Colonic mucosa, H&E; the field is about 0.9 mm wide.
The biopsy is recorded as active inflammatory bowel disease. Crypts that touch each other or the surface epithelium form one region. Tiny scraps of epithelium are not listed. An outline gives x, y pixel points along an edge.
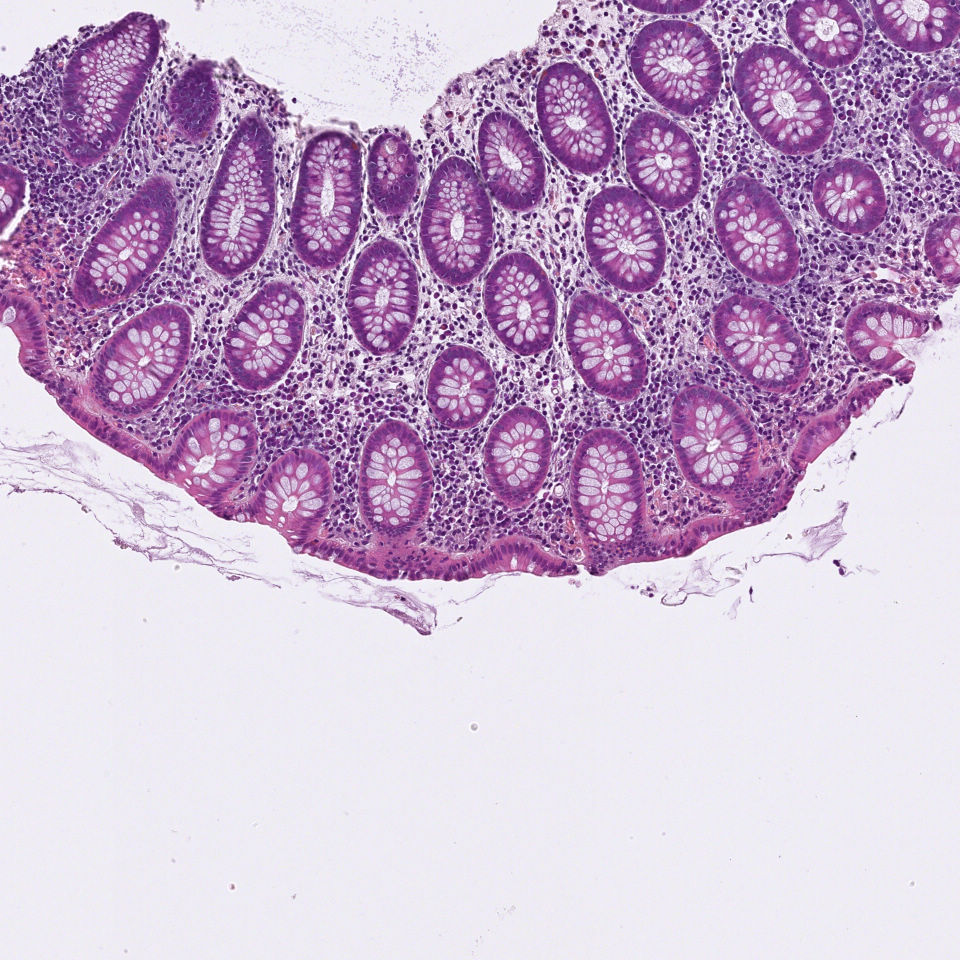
Epithelium makes up about 50% of the tissue, in 28 regions, 7 cut by the border.
Epithelium:
(149, 14) (129, 14) (88, 39) (67, 65) (60, 119) (64, 148) (79, 163) (91, 164) (109, 153) (142, 93) (162, 38) (159, 24)
(206, 62) (200, 62) (187, 70) (172, 89) (169, 98) (172, 122) (185, 137) (193, 141) (202, 140) (211, 131) (221, 109) (220, 92) (212, 69)
(256, 115) (241, 122) (226, 146) (201, 218) (205, 261) (227, 277) (260, 259) (277, 210) (275, 142)
(504, 111) (491, 113) (479, 128) (481, 174) (468, 161) (453, 157) (437, 169) (429, 183) (420, 222) (422, 249) (433, 271) (451, 285) (471, 281) (491, 255) (494, 219) (489, 196) (508, 209) (524, 212) (535, 207) (545, 191) (547, 171) (541, 151) (524, 125)
(560, 62) (536, 86) (538, 123) (551, 153) (569, 169) (592, 174) (613, 156) (614, 126) (591, 76) (576, 64)
(653, 112) (640, 115) (625, 140) (627, 170) (638, 191) (604, 190) (592, 201) (584, 226) (597, 272) (634, 293) (656, 284) (667, 258) (663, 227) (649, 201) (677, 209) (693, 199) (702, 180) (702, 161) (690, 135)
(625, 0) (641, 10) (656, 14) (692, 12) (707, 0)
(646, 26) (630, 50) (631, 68) (644, 90) (685, 116) (705, 110) (723, 81) (715, 44) (700, 27) (685, 21) (662, 20)
(754, 44) (739, 60) (734, 77) (745, 115) (762, 138) (781, 152) (804, 154) (819, 148) (834, 123) (827, 94) (794, 54) (778, 46); excluding (779, 92) (786, 92) (793, 98) (796, 111) (794, 115) (790, 118) (783, 117) (774, 106) (774, 98)
(795, 2) (786, 17) (790, 39) (805, 56) (833, 68) (850, 63) (861, 51) (864, 29) (860, 16) (847, 0); excluding (823, 18) (828, 18) (833, 20) (837, 24) (839, 29) (838, 34) (832, 39) (827, 41) (821, 39) (816, 33) (816, 24) (819, 20)
(870, 0) (881, 31) (904, 49) (917, 53) (947, 47) (959, 32) (958, 0) (922, 0) (928, 5) (928, 13) (919, 21) (904, 11) (905, 0)
(933, 83) (912, 98) (908, 123) (918, 142) (959, 175) (959, 89)
(9, 165) (0, 167) (0, 234) (21, 208) (26, 191) (23, 174)
(166, 178) (150, 179) (91, 242) (74, 280) (78, 302) (102, 308) (128, 297) (163, 259) (179, 214)
(337, 130) (308, 143) (290, 221) (299, 255) (322, 270) (335, 267) (355, 242) (364, 203) (361, 151)
(390, 240) (375, 243) (361, 256) (347, 293) (352, 329) (361, 345) (378, 356) (399, 349) (414, 327) (420, 306) (415, 264)
(384, 134) (374, 142) (369, 151) (369, 188) (371, 197) (381, 212) (397, 215) (411, 203) (419, 169) (408, 144) (393, 134)
(511, 253) (486, 278) (485, 313) (503, 344) (522, 355) (535, 355) (552, 343) (558, 304) (542, 267) (524, 253)
(736, 178) (714, 208) (717, 236) (742, 273) (765, 284) (782, 284) (795, 274) (800, 255) (791, 223) (764, 186)
(843, 159) (817, 177) (813, 201) (830, 225) (862, 235) (881, 223) (887, 201) (879, 177) (869, 166) (855, 159)
(948, 215) (930, 225) (924, 249) (939, 279) (954, 288) (959, 286) (959, 215)
(0, 292) (0, 322) (18, 340) (22, 368) (44, 385) (59, 407) (100, 442) (146, 467) (156, 477) (182, 488) (221, 519) (267, 525) (296, 554) (331, 560) (382, 580) (462, 582) (501, 573) (550, 578) (579, 573) (574, 563) (551, 556) (521, 537) (503, 539) (481, 552) (458, 557) (412, 542) (411, 536) (429, 510) (434, 482) (420, 438) (400, 421) (390, 421) (370, 437) (361, 461) (360, 510) (378, 541) (371, 550) (320, 536) (333, 483) (328, 465) (310, 450) (297, 449) (271, 467) (249, 500) (233, 502) (231, 495) (251, 470) (257, 450) (257, 431) (245, 415) (225, 409) (207, 411) (164, 453) (152, 451) (99, 415) (105, 412) (119, 418) (135, 418) (166, 396) (190, 353) (192, 326) (182, 308) (174, 304) (157, 306) (131, 320) (109, 340) (87, 381) (81, 383) (54, 369) (45, 321) (34, 304) (21, 295)
(285, 282) (275, 282) (261, 289) (237, 315) (224, 342) (224, 354) (232, 375) (241, 385) (254, 391) (278, 382) (295, 361) (302, 345) (306, 304) (298, 291)
(452, 346) (431, 371) (427, 399) (441, 423) (462, 430) (486, 417) (495, 402) (497, 385) (483, 355) (469, 347)
(578, 297) (566, 322) (566, 344) (574, 367) (600, 395) (620, 401) (634, 398) (648, 373) (643, 344) (615, 304) (596, 294)
(940, 316) (894, 303) (860, 307) (847, 324) (847, 345) (862, 363) (886, 377) (858, 387) (836, 411) (810, 425) (787, 469) (761, 467) (754, 428) (737, 404) (712, 388) (693, 386) (683, 391) (671, 411) (678, 463) (694, 486) (729, 506) (727, 514) (697, 521) (683, 531) (664, 532) (650, 522) (642, 465) (632, 444) (612, 429) (590, 433) (578, 448) (570, 478) (570, 500) (584, 554) (581, 564) (600, 577) (622, 565) (683, 558) (710, 541) (776, 517) (808, 465) (842, 436) (851, 419) (864, 415) (893, 379) (901, 384) (911, 381) (915, 366) (897, 343) (925, 338) (930, 329) (942, 326)
(725, 300) (714, 316) (714, 335) (726, 360) (760, 388) (785, 392) (800, 384) (809, 358) (789, 321) (763, 299) (735, 295)
(529, 407) (517, 407) (504, 415) (484, 447) (484, 469) (491, 487) (513, 506) (537, 494) (551, 462) (553, 439) (549, 425)